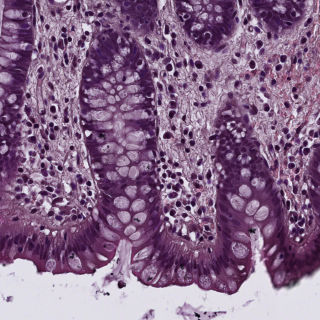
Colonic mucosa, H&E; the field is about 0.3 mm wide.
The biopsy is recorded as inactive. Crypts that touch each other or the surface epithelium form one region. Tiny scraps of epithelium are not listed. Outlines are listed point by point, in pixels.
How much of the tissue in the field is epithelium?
About 50%.
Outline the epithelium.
0,0 0,264 29,261 44,273 82,276 107,266 123,249 129,252 129,271 144,285 194,285 227,295 250,277 257,253 277,288 296,285 319,269 319,146 308,168 315,227 308,238 295,241 253,126 230,96 213,123 215,244 196,247 163,221 152,73 139,45 118,30 103,33 89,51 78,94 80,125 99,188 96,210 77,225 46,229 15,217 9,188 21,159 20,122 37,18 35,0
113,0 136,31 140,33 152,33 156,28 158,16 157,0
173,0 184,33 202,53 220,51 233,36 238,17 236,0
248,0 254,14 266,28 283,37 303,21 309,0